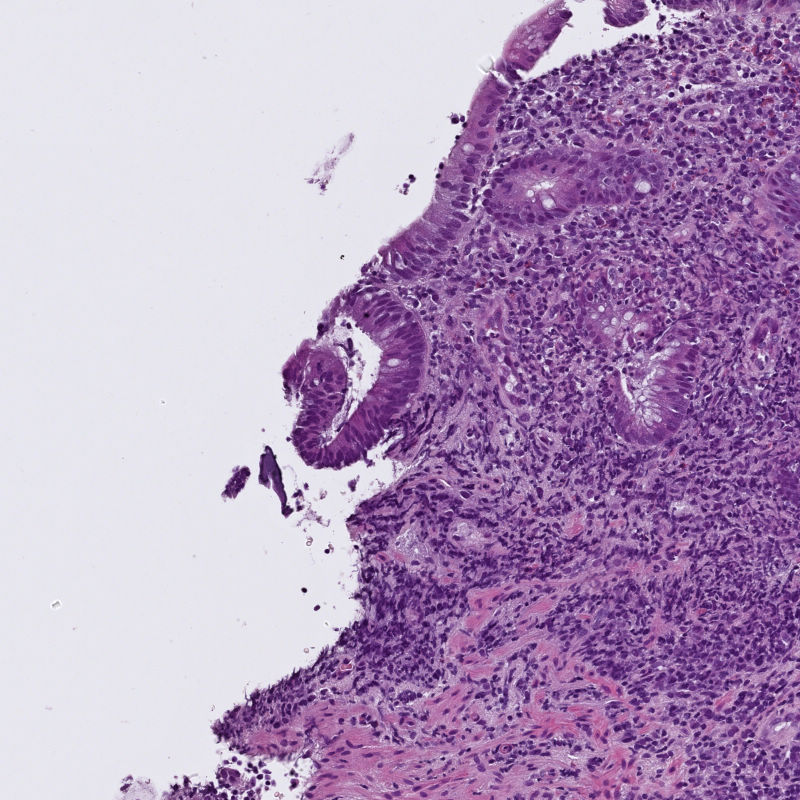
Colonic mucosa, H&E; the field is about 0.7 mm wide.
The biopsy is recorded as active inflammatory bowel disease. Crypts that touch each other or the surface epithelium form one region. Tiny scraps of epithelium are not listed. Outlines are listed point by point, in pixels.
Epithelium:
563,2 540,11 507,42 476,93 425,213 360,268 354,286 323,312 316,336 303,340 285,365 284,392 301,399 291,439 308,465 338,470 378,444 396,415 413,419 428,343 398,290 419,281 468,228 472,188 492,145 499,108 520,73 535,66 571,18; excluding 350,318 380,349 381,359 377,379 366,397 358,405 353,415 342,425 341,431 335,437 329,435 329,430 335,416 343,406 347,393 347,372 338,355 335,338 337,319 340,316
603,18 607,24 616,28 630,27 644,18 647,7 644,0 605,0
659,0 679,12 727,10 764,17 799,9 799,0
483,209 500,229 527,236 561,223 580,206 614,206 656,197 664,186 666,166 657,155 642,149 602,151 589,158 574,148 553,147 517,158 497,171 485,192
798,153 771,172 758,197 758,203 762,210 761,220 766,227 799,240
607,274 577,294 576,327 598,349 626,354 604,378 602,394 617,432 652,446 685,417 701,359 699,330 687,304 662,285
792,453 778,464 775,481 780,495 799,510 799,453
Epithelium makes up about 15% of the tissue, in 7 regions, 5 cut by the border.